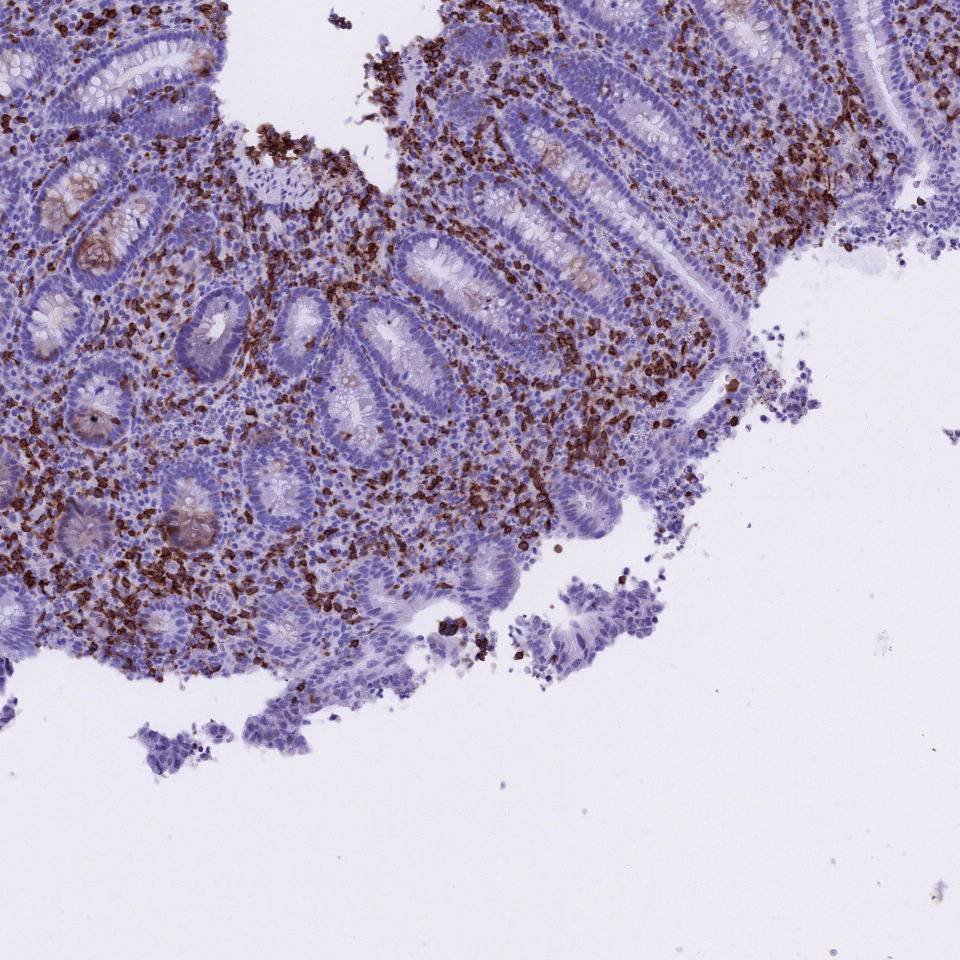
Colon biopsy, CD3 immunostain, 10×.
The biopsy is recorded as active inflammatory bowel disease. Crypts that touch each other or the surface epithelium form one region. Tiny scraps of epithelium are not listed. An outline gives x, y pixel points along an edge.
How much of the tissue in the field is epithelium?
About 40%.
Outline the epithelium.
53,41 14,37 0,42 0,106 23,98 56,67 61,52
225,43 204,30 173,30 117,48 69,84 45,117 52,125 90,124 173,85 133,114 133,129 142,139 186,136 212,119 216,96 208,83 223,67; excluding 184,57 184,60 179,63 171,63 163,66 151,67 147,71 137,73 129,80 124,81 119,86 116,83 117,79 130,68 141,65 144,62 155,57 164,57 169,54 172,55 177,53 182,54
445,110 447,117 461,126 479,123 485,120 491,111 485,100 468,93 455,96
507,45 494,29 478,24 457,30 448,41 448,52 460,64 486,64 504,58
519,101 505,110 503,119 521,158 645,262 672,292 698,311 714,333 714,356 668,409 665,430 634,457 628,486 636,497 647,498 673,483 686,467 683,443 710,427 749,392 750,372 737,358 735,347 750,334 750,311 718,272 640,200 595,151 544,109; excluding 728,370 732,376 739,381 739,388 737,390 727,391 704,413 696,418 692,418 689,415 691,408 701,401 724,370
556,59 555,72 568,93 658,169 713,204 735,199 721,166 671,106 638,79 596,57 563,54
558,0 612,41 641,53 658,52 667,40 668,27 659,0
689,0 721,51 785,107 808,116 821,109 817,75 766,0
826,0 858,96 871,119 894,132 900,143 899,163 890,175 891,193 900,196 906,180 925,162 924,184 934,194 922,208 924,215 939,222 959,222 959,145 944,145 921,111 902,56 892,0
13,168 0,170 0,233 15,213 22,195 22,179
118,149 106,141 82,148 49,175 32,209 35,239 66,239 119,178 123,163
166,176 139,177 108,202 83,231 70,261 73,275 83,288 89,291 109,288 144,248 173,197
163,243 167,247 189,246 215,255 220,245 217,220 203,210 192,210 182,218
401,239 395,269 405,286 533,375 552,367 555,355 532,309 494,269 444,233
466,181 466,204 479,222 598,316 617,325 630,322 633,305 619,277 545,201 508,177 489,171 477,172
0,277 0,339 15,315 15,291
60,275 41,283 24,310 21,347 26,358 38,365 54,363 66,355 87,324 88,305 71,282
109,359 97,360 80,371 67,394 67,425 81,442 94,448 108,447 122,437 133,409 130,377
233,288 220,288 207,295 178,332 173,356 197,384 222,380 247,334 250,303
307,286 298,287 285,298 272,323 272,358 290,374 300,374 309,366 331,323 329,303
384,296 370,297 353,310 312,378 326,439 364,470 385,467 399,448 380,374 438,418 450,417 462,406 453,368 411,309
0,446 0,510 11,503 17,486 24,475 24,467 15,452
74,499 64,507 58,520 55,544 65,557 79,566 92,567 104,559 113,544 112,520 97,503
185,460 165,477 160,492 160,527 170,544 185,552 196,552 214,546 225,510 211,470 200,461
265,430 247,444 243,483 258,521 292,535 313,517 311,478 295,446 275,430
565,478 556,486 554,498 570,528 590,540 599,540 608,535 622,513 616,499 584,475
14,578 0,582 0,689 14,673 15,661 32,656 38,645 35,603
160,596 143,604 136,617 136,625 152,647 172,653 177,651 188,638 187,611 181,600
511,538 490,527 470,534 455,584 405,577 379,557 357,564 348,577 349,591 375,630 345,642 314,668 296,675 277,697 266,702 262,713 247,721 245,739 303,754 309,749 300,730 310,724 310,715 325,707 354,712 382,698 386,688 402,700 409,698 416,685 407,658 421,636 406,627 418,612 447,600 461,608 464,622 487,630 492,613 507,608 519,584
266,596 253,611 257,642 278,661 296,660 310,647 316,627 305,601 290,592
427,637 427,642 434,661 438,662 449,657 451,659 450,664 454,667 457,666 459,663 458,654 466,646 467,642 456,637 434,633
647,581 639,581 631,591 619,585 611,594 599,584 589,589 574,577 560,599 571,614 583,616 584,621 571,620 566,630 537,614 523,614 509,628 512,645 531,658 532,667 549,666 555,678 562,681 591,666 597,654 622,634 639,639 651,635 664,607
138,731 138,738 148,752 151,766 160,774 175,771 181,763 201,750 199,743 188,733 177,733 169,737 148,727